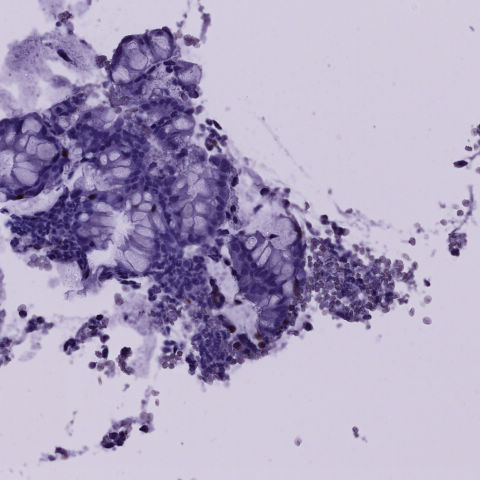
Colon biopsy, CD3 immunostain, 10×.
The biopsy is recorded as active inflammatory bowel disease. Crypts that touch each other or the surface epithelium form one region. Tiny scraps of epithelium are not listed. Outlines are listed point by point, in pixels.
Epithelium makes up about 40% of the tissue, in 2 regions, 1 cut by the border.
Epithelium:
164,27 125,37 104,84 0,120 0,204 31,209 67,174 76,244 86,256 114,246 109,263 86,261 87,291 148,276 165,251 202,244 225,219 232,164 195,142 190,106 153,89 171,75 193,94 204,78
292,215 276,215 258,229 244,227 229,244 238,288 257,311 258,335 270,342 289,325 290,304 305,284 304,232